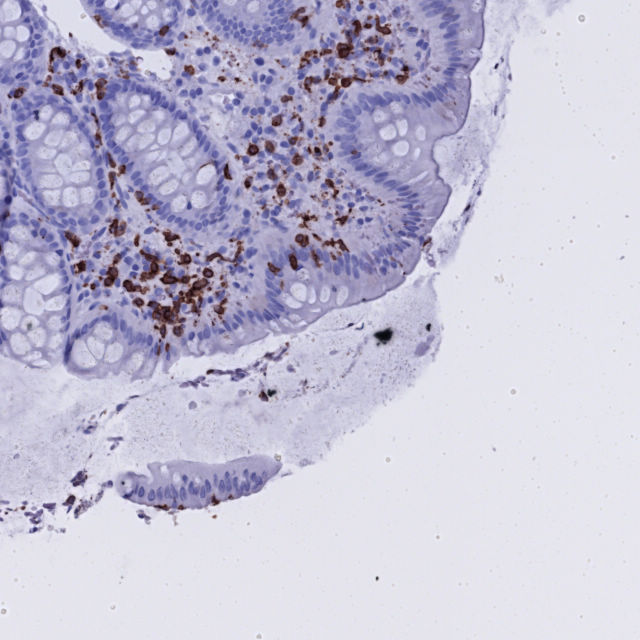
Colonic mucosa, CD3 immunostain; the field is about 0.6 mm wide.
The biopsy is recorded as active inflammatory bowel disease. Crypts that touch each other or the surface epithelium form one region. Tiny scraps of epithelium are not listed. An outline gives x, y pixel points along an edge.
Epithelium makes up about 45% of the tissue, in 7 regions, 4 cut by the border.
Epithelium:
(489, 0) (414, 0) (432, 38) (430, 71) (403, 88) (360, 88) (334, 112) (328, 131) (336, 156) (384, 203) (385, 218) (332, 247) (302, 236) (268, 239) (247, 298) (165, 335) (103, 306) (72, 325) (75, 292) (67, 255) (55, 233) (19, 204) (21, 186) (0, 141) (0, 356) (42, 372) (60, 360) (82, 379) (148, 381) (157, 372) (167, 374) (182, 357) (233, 356) (401, 288) (453, 195) (439, 151) (469, 119)
(0, 0) (0, 87) (37, 82) (48, 68) (49, 23) (31, 0)
(22, 95) (12, 106) (18, 168) (30, 196) (54, 226) (88, 234) (106, 218) (111, 199) (96, 136) (55, 94)
(78, 0) (101, 30) (137, 51) (159, 49) (181, 25) (184, 0)
(111, 80) (98, 97) (101, 127) (139, 203) (192, 240) (222, 236) (234, 216) (227, 154) (173, 98) (128, 77)
(188, 0) (223, 43) (274, 57) (303, 49) (318, 29) (308, 0)
(283, 464) (265, 454) (224, 463) (173, 459) (150, 463) (144, 472) (127, 470) (114, 487) (123, 500) (139, 506) (203, 510) (259, 493) (281, 474)